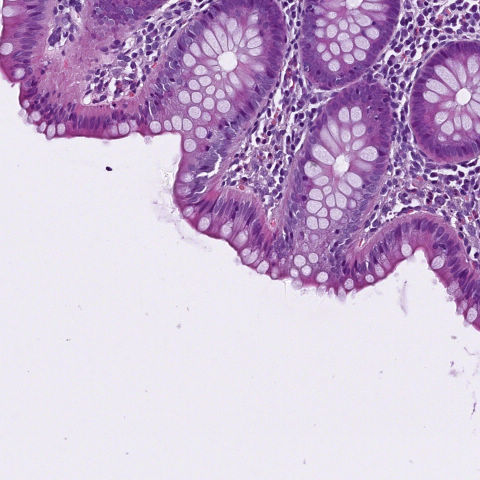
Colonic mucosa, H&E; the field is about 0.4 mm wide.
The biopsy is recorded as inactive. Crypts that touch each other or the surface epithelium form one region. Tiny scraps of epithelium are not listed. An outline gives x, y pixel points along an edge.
Epithelium:
2,0 0,70 18,85 26,122 47,139 178,134 172,194 182,218 226,242 245,266 343,297 386,279 421,250 458,313 479,331 479,272 451,226 412,215 363,242 393,137 391,98 380,84 360,82 325,106 274,217 253,195 219,185 218,162 244,139 283,67 287,26 273,0 213,3 171,41 137,95 114,107 84,103 47,63 54,0
84,37 94,45 104,45 134,29 170,0 85,0
307,78 332,89 368,71 395,30 402,0 361,0 353,7 347,0 305,0 300,52
477,41 451,42 440,50 412,90 410,123 427,153 448,163 479,155
Epithelium makes up about 65% of the tissue, in 4 regions, 4 cut by the border.